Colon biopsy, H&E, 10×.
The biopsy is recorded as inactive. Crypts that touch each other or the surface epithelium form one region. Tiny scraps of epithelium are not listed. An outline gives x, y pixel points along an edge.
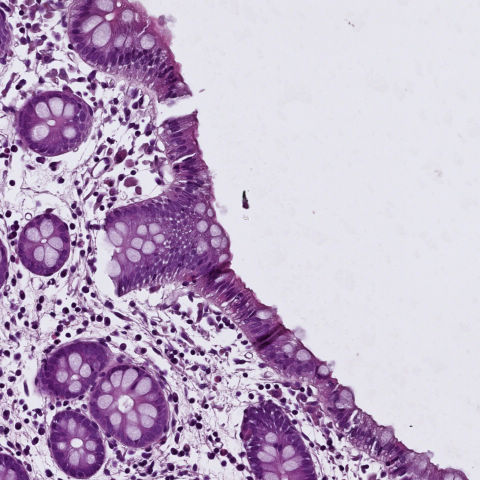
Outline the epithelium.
(43, 91) (15, 113) (15, 127) (27, 147) (44, 156) (56, 157) (73, 151) (86, 140) (95, 114) (82, 99) (71, 93)
(70, 0) (68, 36) (83, 60) (144, 86) (168, 107) (189, 95) (170, 38) (131, 0)
(166, 119) (158, 137) (171, 183) (156, 197) (111, 211) (102, 226) (113, 249) (109, 277) (116, 294) (156, 292) (167, 285) (195, 291) (233, 319) (275, 370) (311, 384) (340, 433) (381, 464) (389, 479) (470, 479) (459, 469) (441, 468) (424, 453) (408, 448) (390, 427) (367, 414) (352, 389) (231, 267) (230, 237) (217, 218) (213, 179) (199, 146) (198, 113)
(49, 210) (29, 221) (17, 243) (17, 254) (25, 268) (44, 278) (64, 266) (71, 250) (67, 225)
(42, 365) (37, 385) (43, 392) (63, 400) (77, 400) (88, 392) (90, 411) (122, 444) (139, 449) (168, 429) (170, 411) (161, 384) (138, 364) (114, 362) (100, 344) (74, 341)
(0, 453) (0, 479) (29, 479) (27, 473) (19, 461) (8, 455)
(64, 410) (50, 425) (48, 447) (61, 470) (71, 477) (85, 479) (93, 476) (104, 463) (105, 445) (99, 430) (87, 417) (74, 410)
(245, 412) (241, 435) (256, 479) (319, 479) (299, 432) (279, 408) (261, 403)
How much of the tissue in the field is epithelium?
About 45%.